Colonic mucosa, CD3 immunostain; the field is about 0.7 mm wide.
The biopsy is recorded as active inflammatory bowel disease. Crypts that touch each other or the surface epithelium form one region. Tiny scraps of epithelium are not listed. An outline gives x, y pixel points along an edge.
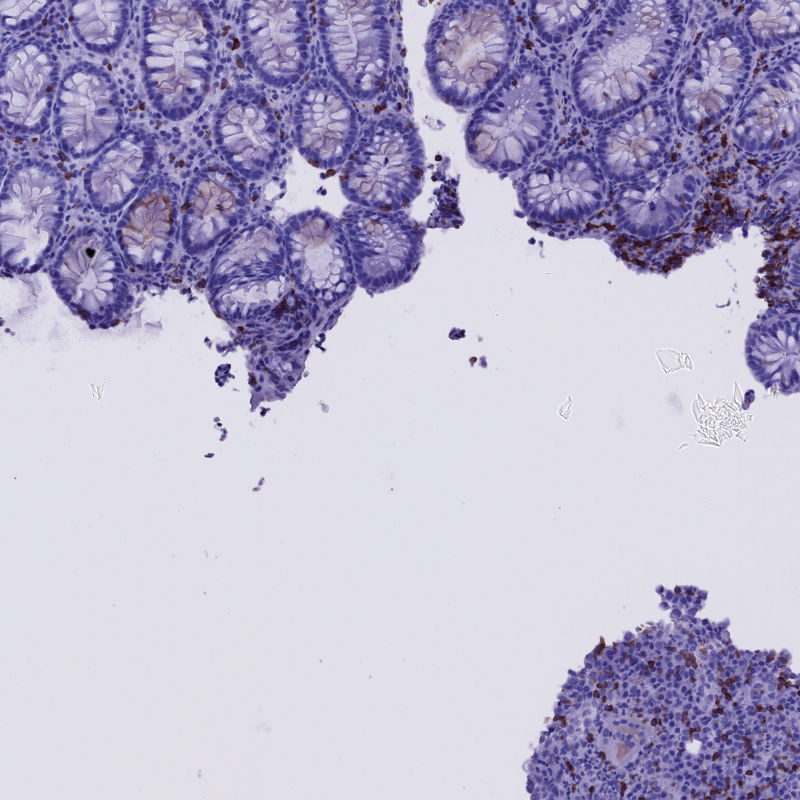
Epithelium:
387,0 317,0 323,53 336,81 310,80 292,109 301,155 320,169 344,166 345,210 336,218 309,209 239,231 249,212 247,184 279,165 279,122 262,95 246,85 224,94 213,135 227,165 204,165 181,201 176,182 153,172 154,137 125,119 106,69 79,61 61,75 58,57 43,41 7,47 0,58 0,121 34,135 53,119 64,151 95,158 84,188 96,211 126,209 116,227 121,253 96,227 68,237 47,270 60,300 97,329 116,326 133,303 131,270 158,272 170,262 179,213 188,253 217,248 206,293 229,324 291,335 348,299 357,285 387,291 405,282 423,255 420,230 407,214 425,179 423,139 411,121 391,115 373,121 353,149 352,99 375,98 391,66
0,25 11,31 34,27 58,0 0,0
67,0 71,29 85,48 98,55 108,55 122,45 130,27 131,0
145,0 139,57 144,88 156,110 180,121 198,110 209,91 215,24 202,0
242,0 239,29 247,63 269,85 286,88 295,84 309,58 307,0
455,0 428,31 432,89 456,110 482,102 466,129 469,154 485,169 516,171 551,136 557,118 551,74 535,59 511,66 518,35 503,0
616,0 587,38 570,76 582,115 613,120 597,134 598,160 570,153 527,170 518,183 519,205 530,218 549,224 580,221 601,205 600,166 619,184 614,212 620,226 654,237 671,231 699,191 689,165 656,169 674,128 671,103 653,96 679,57 684,14 679,0
529,16 540,37 552,44 561,44 587,23 599,0 529,0
799,0 750,0 742,16 708,30 676,85 682,125 701,131 731,111 749,78 753,49 774,50 799,37
799,48 775,65 742,105 731,135 743,149 775,151 799,141
0,148 0,263 24,279 58,244 68,185 50,162 29,157 9,166
799,154 773,180 772,194 782,204 799,204
754,324 745,342 745,358 751,373 773,393 799,393 799,318 767,319
Epithelium makes up about 55% of the tissue, in 13 regions, 13 cut by the border.